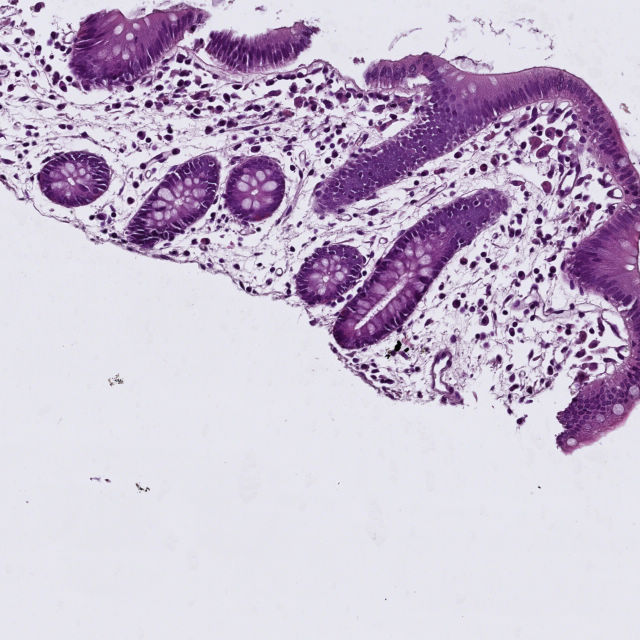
Colon biopsy, H&E, 10×.
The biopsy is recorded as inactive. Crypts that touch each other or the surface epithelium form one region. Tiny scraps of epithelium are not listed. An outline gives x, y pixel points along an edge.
Epithelium:
(209, 14) (190, 4) (156, 10) (141, 18) (102, 10) (81, 24) (70, 66) (87, 90) (110, 92) (147, 74) (186, 34) (203, 28)
(317, 30) (301, 21) (256, 36) (212, 30) (206, 38) (198, 38) (194, 47) (203, 50) (218, 68) (237, 76) (248, 76) (296, 61) (310, 47)
(371, 65) (363, 75) (367, 87) (422, 93) (426, 117) (349, 160) (323, 182) (314, 201) (323, 215) (374, 196) (523, 107) (564, 105) (590, 153) (609, 176) (616, 210) (567, 261) (567, 272) (615, 310) (628, 354) (612, 373) (572, 400) (560, 416) (557, 443) (573, 452) (623, 425) (639, 402) (639, 174) (608, 107) (583, 80) (552, 67) (476, 73) (430, 53)
(101, 156) (88, 151) (57, 154) (38, 175) (42, 192) (52, 202) (71, 209) (93, 203) (105, 194) (112, 179) (111, 169)
(217, 160) (200, 155) (173, 168) (129, 222) (129, 241) (149, 251) (200, 220) (216, 198) (221, 177)
(266, 156) (244, 161) (227, 180) (225, 203) (232, 214) (248, 223) (271, 217) (281, 205) (287, 186) (279, 165)
(358, 249) (344, 244) (318, 248) (305, 260) (295, 277) (295, 287) (300, 298) (316, 307) (328, 305) (347, 293) (355, 285) (365, 263)
(510, 200) (495, 188) (484, 188) (430, 213) (403, 232) (339, 313) (333, 327) (338, 344) (359, 350) (399, 330) (455, 255)
Epithelium makes up about 35% of the tissue, in 8 regions, 1 cut by the border.